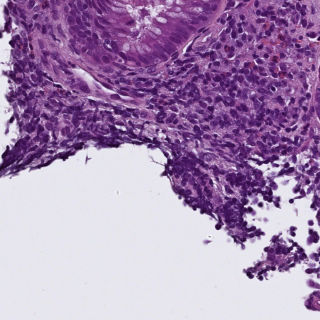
Colon biopsy, H&E, 10×.
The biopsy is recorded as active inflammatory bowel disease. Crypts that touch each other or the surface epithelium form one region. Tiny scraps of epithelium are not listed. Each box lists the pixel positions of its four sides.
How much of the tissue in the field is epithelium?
About 15%.
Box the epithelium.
left=63, top=0, right=223, bottom=69